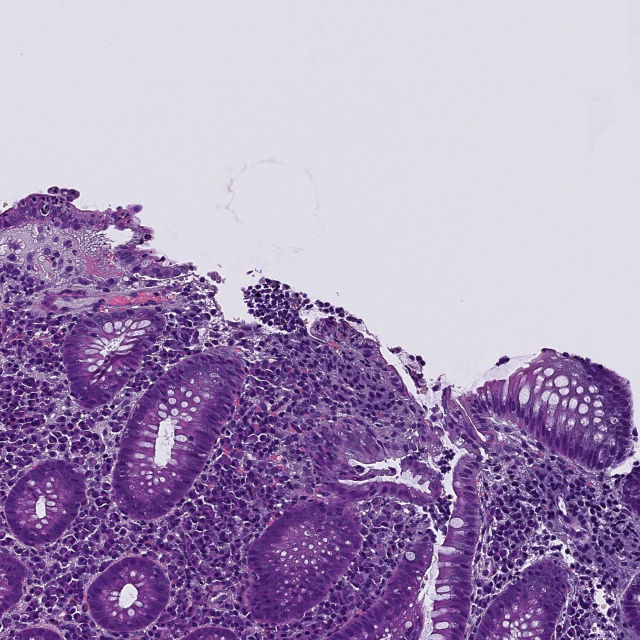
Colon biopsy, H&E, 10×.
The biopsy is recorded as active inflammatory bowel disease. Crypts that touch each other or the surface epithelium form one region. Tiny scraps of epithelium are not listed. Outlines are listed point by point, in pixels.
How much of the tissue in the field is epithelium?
About 40%.
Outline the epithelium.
0,215 0,236 34,225 49,225 79,233 102,232 110,226 120,231 130,230 134,233 133,238 117,248 116,257 128,271 142,278 181,282 195,269 191,263 168,266 164,257 156,256 156,250 150,246 155,232 141,223 138,214 143,206 139,203 119,206 115,210 82,210 74,204 80,196 79,191 54,186 45,194 34,194 15,203
156,311 133,307 91,313 77,323 62,353 72,393 81,405 92,409 110,402 164,329
229,349 182,362 139,401 113,473 117,501 134,519 167,513 209,458 245,378 244,365; excluding 170,420 173,427 173,445 170,450 167,462 164,465 160,465 155,461 156,442 161,423 166,420
627,385 599,364 551,353 458,401 449,385 442,391 442,426 421,416 415,424 417,434 401,443 349,421 317,429 308,443 312,460 338,497 287,509 250,546 252,615 266,624 284,623 327,594 360,546 354,510 358,501 383,496 418,506 432,503 442,483 425,462 429,454 436,456 447,431 462,455 452,474 454,501 441,545 445,551 438,552 428,639 463,639 480,528 479,476 483,453 495,440 495,421 516,424 589,469 612,468 627,458 633,408; excluding 431,492 430,493 426,493 425,492 422,493 419,490 416,490 412,487 408,487 403,483 396,483 391,481 373,481 372,482 366,482 362,484 352,484 351,485 342,483 341,481 344,479 362,480 374,477 376,475 381,475 382,476 384,474 388,476 392,476 396,473 395,468 389,466 387,469 383,468 382,469 375,469 370,464 374,463 376,461 381,461 385,457 389,458 391,456 393,456 394,457 398,457 400,459 400,463 399,464 401,468 400,472 401,474 403,472 409,470 414,476 416,474 421,475 422,478 418,482 421,484 426,479 429,480 430,483 428,488
313,323 309,330 312,336 325,345 336,344 360,352 398,399 404,402 411,399 402,377 394,365 383,356 379,343 365,337 348,322 333,316 323,317
63,460 48,460 17,482 5,502 8,525 24,543 40,546 55,541 77,515 85,497 85,482
632,470 624,481 622,490 622,500 625,505 633,513 639,517 639,466
8,554 0,555 0,617 19,601 26,575 23,564
8,639 62,639 62,638 51,629 45,627 32,627 17,633
145,557 129,557 114,564 90,588 91,614 103,628 131,633 154,621 166,606 168,581 162,569
183,639 237,639 231,631 221,627 204,627
433,545 416,543 406,550 381,600 327,639 422,639 425,616 420,596
565,567 544,559 527,568 495,599 475,639 551,639 568,593
639,575 625,594 622,602 626,622 639,637